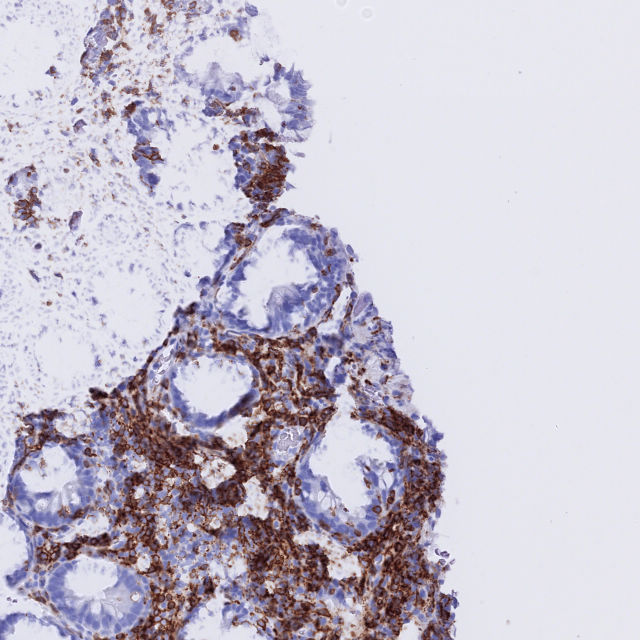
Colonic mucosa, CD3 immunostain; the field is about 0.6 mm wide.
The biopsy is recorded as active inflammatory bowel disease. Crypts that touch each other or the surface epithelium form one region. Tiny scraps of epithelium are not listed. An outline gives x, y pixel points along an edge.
Epithelium:
155,105 136,108 126,119 126,132 135,138 131,159 138,168 139,181 150,194 156,190 161,180 157,172 158,166 165,163 159,148 152,144 159,131 169,134 175,127 175,121 168,114 168,110
174,65 176,77 187,86 197,89 207,104 234,104 245,93 255,91 258,86 256,80 246,82 238,72 225,72 217,62 211,63 201,77 189,72 181,63
276,62 268,79 269,99 282,118 281,131 299,138 313,124 314,104 308,96 311,85 301,71
339,240 331,233 313,233 299,228 287,229 277,239 279,242 289,243 289,256 293,258 297,252 301,252 314,271 304,282 280,285 271,290 264,304 265,322 260,326 250,319 247,305 242,304 235,312 233,310 237,300 245,297 240,286 247,280 246,269 256,267 262,256 261,251 253,247 238,261 227,286 215,291 218,314 232,328 251,335 290,334 309,325 337,300 343,290 348,264
246,356 234,352 220,351 206,354 206,358 211,360 208,366 210,369 213,367 233,369 237,376 244,381 246,390 232,406 211,416 190,405 184,392 176,384 176,379 179,376 183,380 187,379 187,367 191,365 197,368 199,366 199,358 195,357 180,362 170,368 165,378 165,385 172,404 183,421 198,428 220,428 236,417 247,413 259,394 260,374 255,365
73,439 63,443 61,449 64,453 64,461 74,468 75,477 68,481 61,491 55,488 45,491 31,490 21,475 22,471 41,473 46,471 48,465 42,447 37,447 12,468 7,490 25,517 34,525 52,529 71,527 86,519 93,510 98,497 99,475 90,454
370,424 361,428 363,433 373,439 382,440 393,459 380,460 363,454 355,460 362,475 364,494 368,500 358,510 351,513 332,489 328,478 314,472 310,459 318,451 315,446 302,455 294,483 295,495 308,515 321,528 344,540 362,539 377,527 387,492 386,475 397,472 402,456 396,440
0,621 0,639 8,639 8,636 15,632 15,625 20,621 30,625 37,623 39,626 47,628 52,626 62,639 82,639 71,628 65,627 51,618 40,618 30,611 15,611
26,529 23,531 26,557 14,570 4,576 5,584 10,589 14,589 27,579 33,565 36,545 33,541 32,534
48,580 46,589 56,611 72,624 95,632 120,633 132,627 145,614 149,603 148,592 138,575 123,563 114,565 110,573 116,580 98,599 79,596 69,587 67,575 77,572 80,562 77,558 59,565
200,603 196,603 185,612 179,621 175,639 195,639 187,637 188,627 194,624 200,618 200,610 203,608
223,604 221,609 222,628 229,630 239,626 253,626 252,619 244,606 233,601 228,601
Epithelium makes up about 20% of the tissue, in 12 regions, 2 cut by the border.